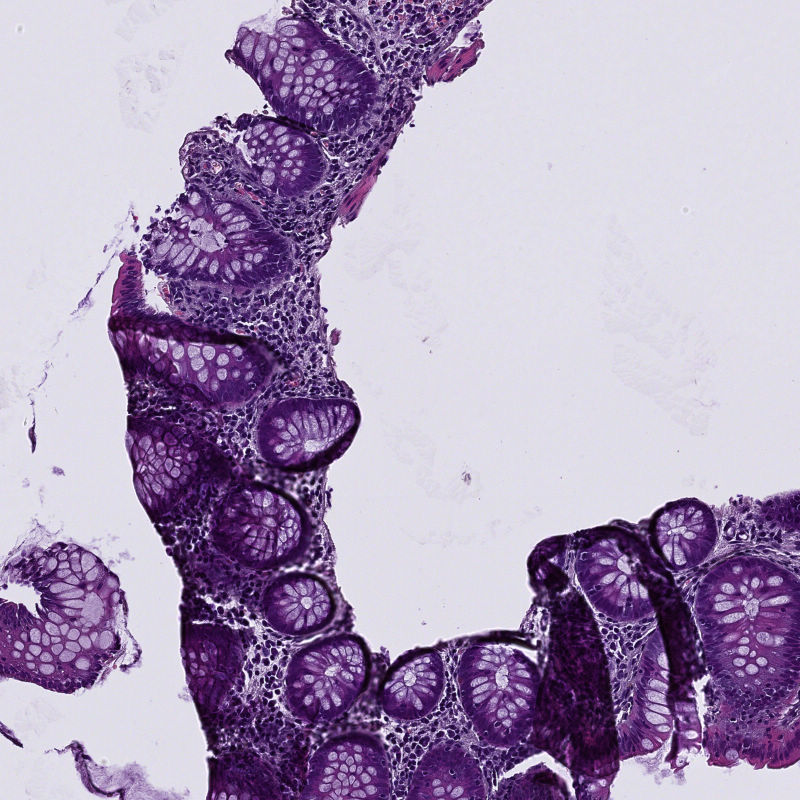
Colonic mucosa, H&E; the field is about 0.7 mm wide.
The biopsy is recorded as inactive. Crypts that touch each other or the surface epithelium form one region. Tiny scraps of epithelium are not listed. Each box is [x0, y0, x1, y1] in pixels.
Epithelium:
[231, 12, 379, 198]
[109, 249, 273, 408]
[149, 185, 294, 292]
[125, 416, 225, 515]
[212, 478, 314, 570]
[257, 398, 362, 474]
[575, 498, 719, 622]
[762, 490, 799, 533]
[0, 542, 126, 694]
[181, 625, 244, 711]
[261, 571, 339, 638]
[285, 633, 371, 724]
[458, 630, 544, 747]
[528, 537, 567, 589]
[571, 556, 799, 799]
[206, 752, 277, 799]
[298, 732, 391, 799]
[378, 647, 446, 721]
[407, 745, 487, 799]
[511, 770, 562, 799]
Epithelium makes up about 55% of the tissue, in 20 regions, 7 cut by the border.